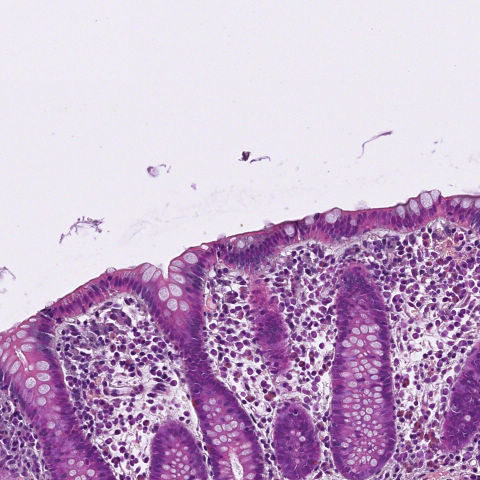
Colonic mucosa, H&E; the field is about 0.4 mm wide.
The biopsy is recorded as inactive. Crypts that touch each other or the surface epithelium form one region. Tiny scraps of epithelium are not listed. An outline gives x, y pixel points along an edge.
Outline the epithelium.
479,194 424,191 386,207 336,207 190,247 171,261 165,274 150,263 108,270 0,333 0,389 36,431 49,479 117,479 75,415 56,355 56,336 63,323 87,315 101,303 133,297 180,357 211,466 207,468 192,433 170,421 152,441 149,479 266,479 255,427 210,361 205,333 205,282 210,271 228,266 254,275 289,247 306,241 339,245 370,231 405,233 436,220 458,224 479,237
256,281 251,287 255,340 261,348 270,372 274,376 280,376 286,373 291,363 286,330 275,301 260,282
352,267 340,279 336,300 331,452 344,477 368,479 390,460 398,438 392,331 378,288 365,270
479,342 472,350 452,391 442,438 437,442 449,451 467,445 479,428
289,403 278,412 274,425 276,460 286,477 304,479 318,463 321,446 309,415
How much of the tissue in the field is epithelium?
About 45%.